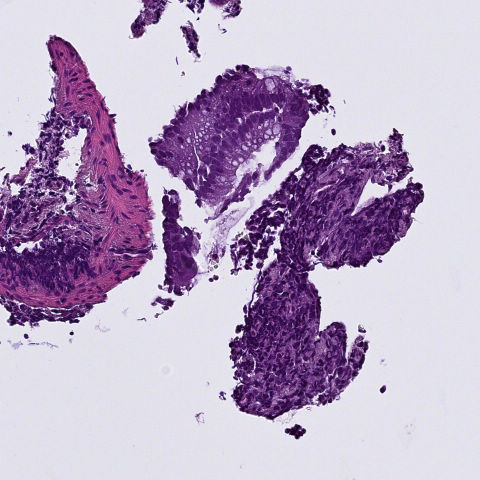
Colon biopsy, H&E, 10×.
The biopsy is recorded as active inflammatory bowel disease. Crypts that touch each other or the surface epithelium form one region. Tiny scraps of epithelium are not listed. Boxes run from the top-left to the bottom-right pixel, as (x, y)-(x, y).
Epithelium:
(149, 68)-(309, 212)
(162, 188)-(198, 295)
Epithelium makes up about 15% of the tissue, in 2 regions.